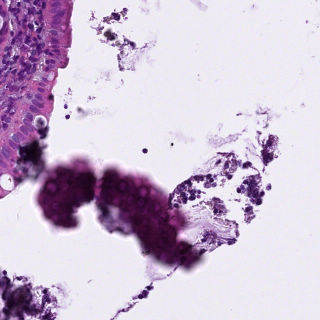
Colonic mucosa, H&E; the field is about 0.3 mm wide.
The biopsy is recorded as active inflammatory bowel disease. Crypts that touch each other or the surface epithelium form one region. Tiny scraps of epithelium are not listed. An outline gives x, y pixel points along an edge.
Epithelium makes up about 15% of the tissue, in 1 region, 1 cut by the border.
Epithelium:
74,0 49,0 46,36 32,63 34,77 27,86 13,127 0,142 0,200 41,169 42,141 47,135 54,108 53,88 58,70 65,68 70,59